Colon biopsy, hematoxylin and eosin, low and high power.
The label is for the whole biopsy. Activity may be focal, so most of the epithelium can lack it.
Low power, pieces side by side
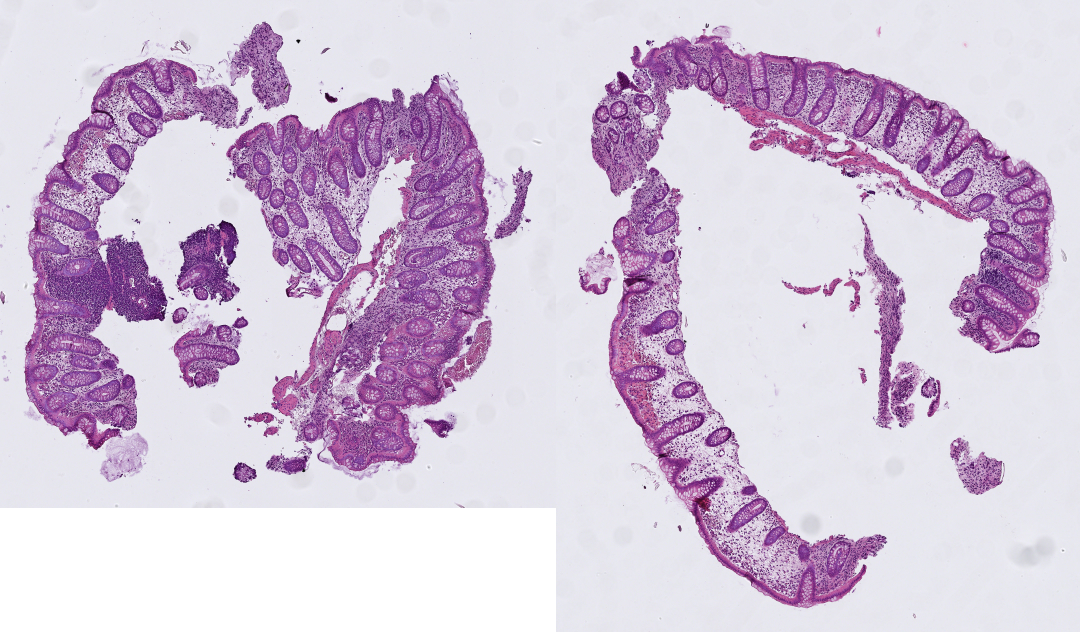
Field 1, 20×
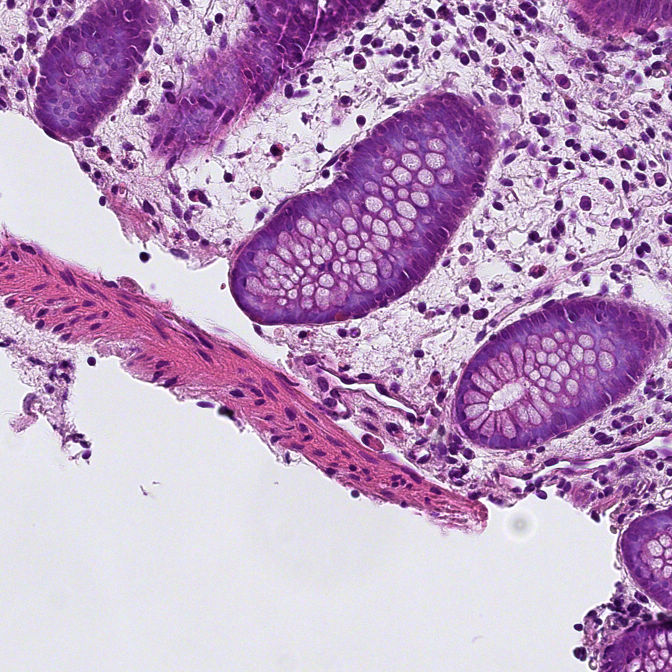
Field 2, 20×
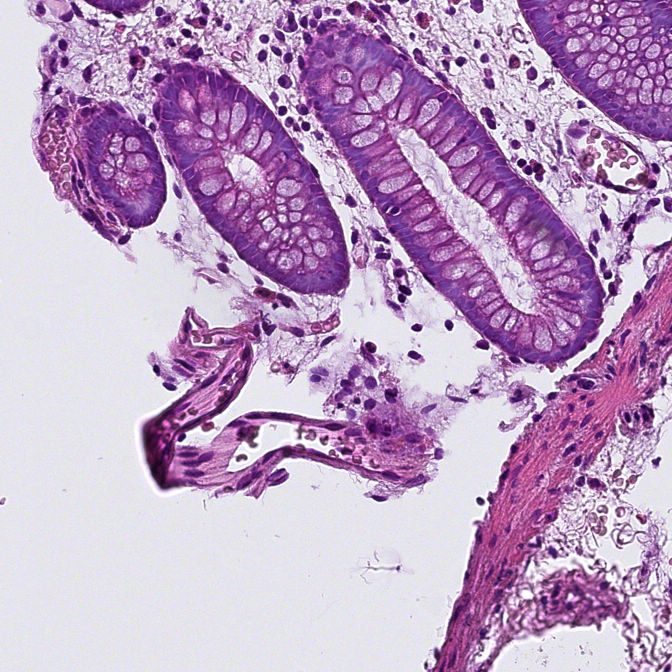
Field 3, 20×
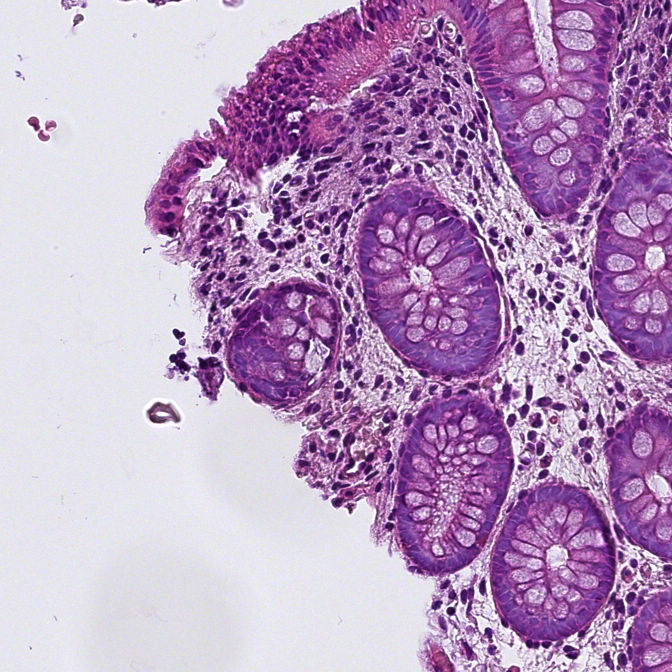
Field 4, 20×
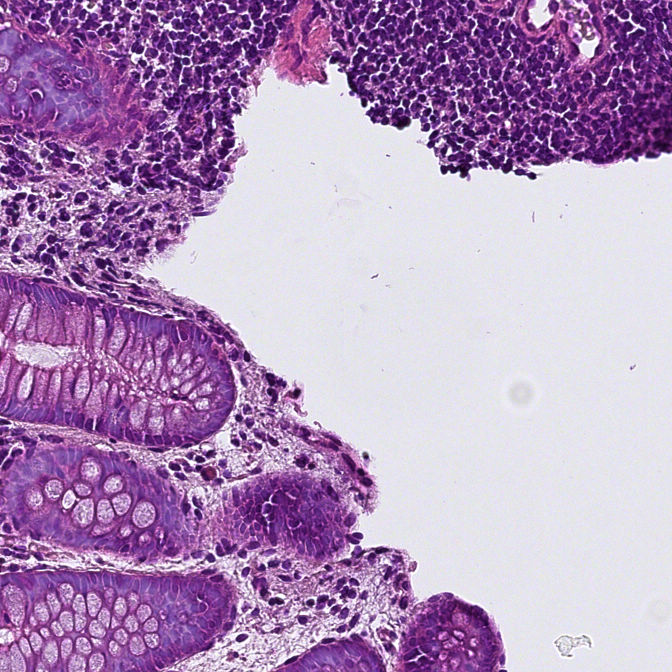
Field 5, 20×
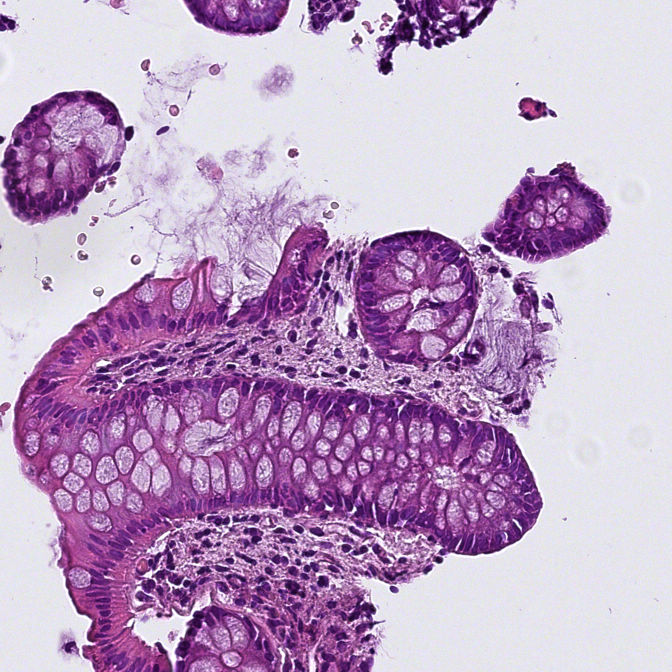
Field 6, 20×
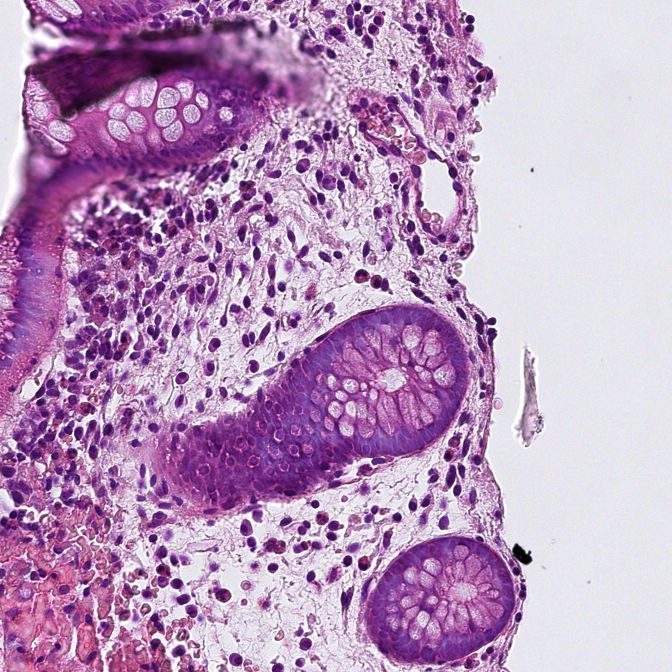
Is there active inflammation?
Inactive: the epithelium is free of neutrophils.